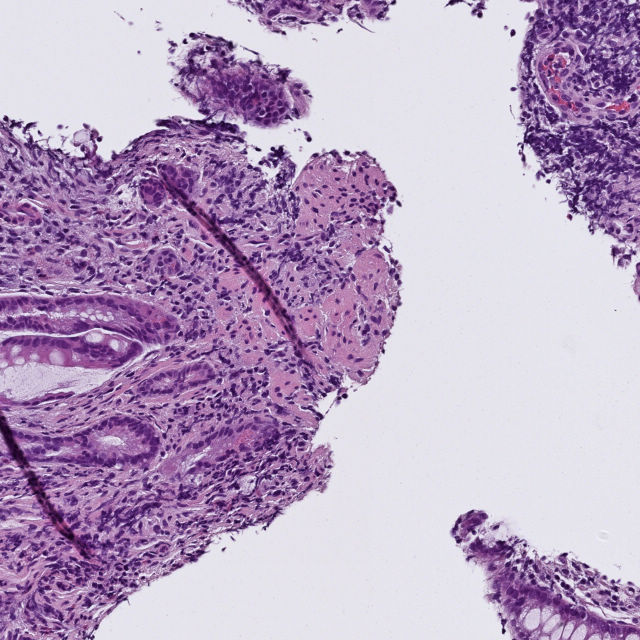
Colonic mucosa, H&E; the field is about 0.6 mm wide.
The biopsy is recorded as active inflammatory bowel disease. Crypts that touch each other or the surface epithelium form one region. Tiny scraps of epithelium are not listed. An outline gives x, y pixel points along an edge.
Epithelium makes up about 15% of the tissue, in 8 regions, 3 cut by the border.
Epithelium:
(175, 76) (182, 96) (240, 115) (260, 128) (273, 129) (290, 118) (292, 107) (283, 89) (252, 73) (222, 73) (189, 64)
(196, 172) (181, 164) (163, 163) (154, 175) (142, 183) (142, 197) (156, 206) (168, 200) (186, 201) (195, 195) (199, 183)
(177, 324) (161, 308) (123, 296) (0, 296) (0, 378) (31, 365) (113, 370) (167, 344)
(216, 374) (206, 362) (195, 362) (162, 369) (139, 383) (135, 390) (147, 399) (160, 401) (187, 391) (205, 388) (214, 380)
(0, 390) (0, 460) (126, 471) (148, 467) (162, 444) (154, 427) (131, 416) (104, 418) (68, 436) (21, 433) (9, 425) (5, 410) (64, 400) (74, 393) (66, 391) (28, 399) (17, 398) (6, 389)
(280, 432) (276, 425) (264, 418) (220, 427) (162, 466) (162, 474) (174, 483) (198, 480) (219, 461) (240, 453) (270, 448) (279, 440)
(487, 516) (480, 511) (475, 513) (473, 510) (461, 515) (451, 530) (451, 533) (454, 536) (456, 542) (459, 543) (461, 541) (466, 541) (469, 538) (466, 535) (469, 532) (474, 534) (476, 532) (475, 527) (478, 526)
(466, 547) (485, 569) (493, 596) (518, 639) (639, 639) (636, 626) (604, 619) (523, 582) (507, 543) (480, 539)